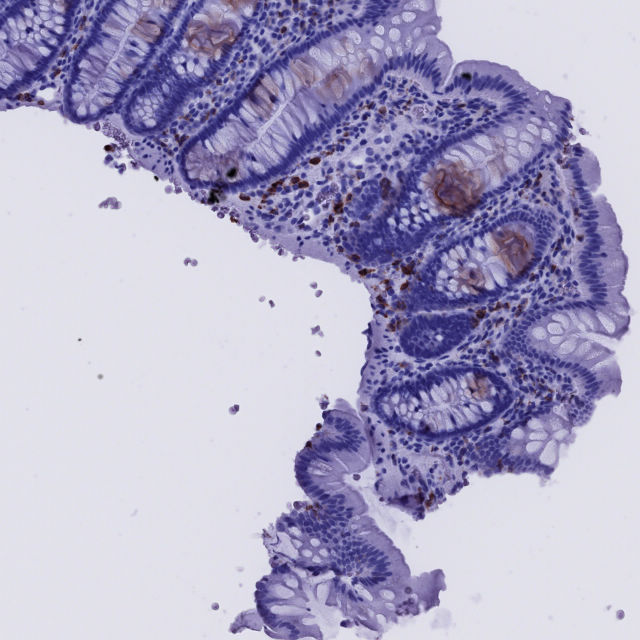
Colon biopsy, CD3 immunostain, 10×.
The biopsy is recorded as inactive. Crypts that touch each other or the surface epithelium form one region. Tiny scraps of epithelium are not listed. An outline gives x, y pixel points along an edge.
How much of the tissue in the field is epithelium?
About 65%.
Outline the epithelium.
(83, 0) (18, 0) (0, 16) (0, 99) (29, 87) (49, 68) (70, 37)
(187, 0) (107, 0) (73, 58) (64, 88) (67, 116) (77, 124) (89, 124) (113, 113)
(266, 0) (198, 0) (125, 105) (121, 119) (136, 136) (163, 130) (223, 70)
(365, 0) (360, 15) (328, 26) (263, 67) (184, 146) (179, 171) (191, 187) (222, 193) (269, 182) (345, 121) (390, 74) (409, 76) (437, 96) (481, 94) (497, 101) (501, 110) (491, 120) (426, 151) (396, 188) (366, 191) (362, 215) (378, 204) (384, 208) (353, 230) (343, 248) (356, 263) (383, 265) (452, 220) (472, 215) (563, 150) (578, 233) (574, 264) (585, 298) (531, 309) (507, 330) (501, 356) (507, 365) (538, 363) (567, 372) (579, 395) (552, 399) (512, 425) (489, 431) (474, 455) (487, 476) (547, 477) (598, 402) (622, 384) (621, 369) (603, 342) (629, 330) (628, 259) (616, 215) (598, 191) (599, 161) (581, 142) (569, 143) (575, 138) (569, 101) (505, 65) (456, 61) (440, 37) (436, 0)
(556, 214) (547, 208) (519, 209) (451, 238) (402, 292) (405, 307) (453, 309) (512, 290) (540, 264) (556, 231)
(512, 391) (495, 373) (477, 365) (450, 366) (414, 381) (388, 384) (371, 402) (390, 427) (427, 441) (442, 441) (493, 422) (511, 403)
(474, 323) (463, 314) (420, 316) (405, 327) (400, 344) (412, 358) (435, 359) (454, 350) (472, 332)
(347, 403) (324, 413) (322, 430) (296, 457) (295, 479) (310, 502) (283, 514) (263, 536) (270, 571) (256, 583) (254, 603) (280, 639) (326, 639) (328, 614) (339, 614) (347, 629) (380, 636) (437, 607) (445, 587) (439, 570) (413, 574) (354, 483) (378, 439)